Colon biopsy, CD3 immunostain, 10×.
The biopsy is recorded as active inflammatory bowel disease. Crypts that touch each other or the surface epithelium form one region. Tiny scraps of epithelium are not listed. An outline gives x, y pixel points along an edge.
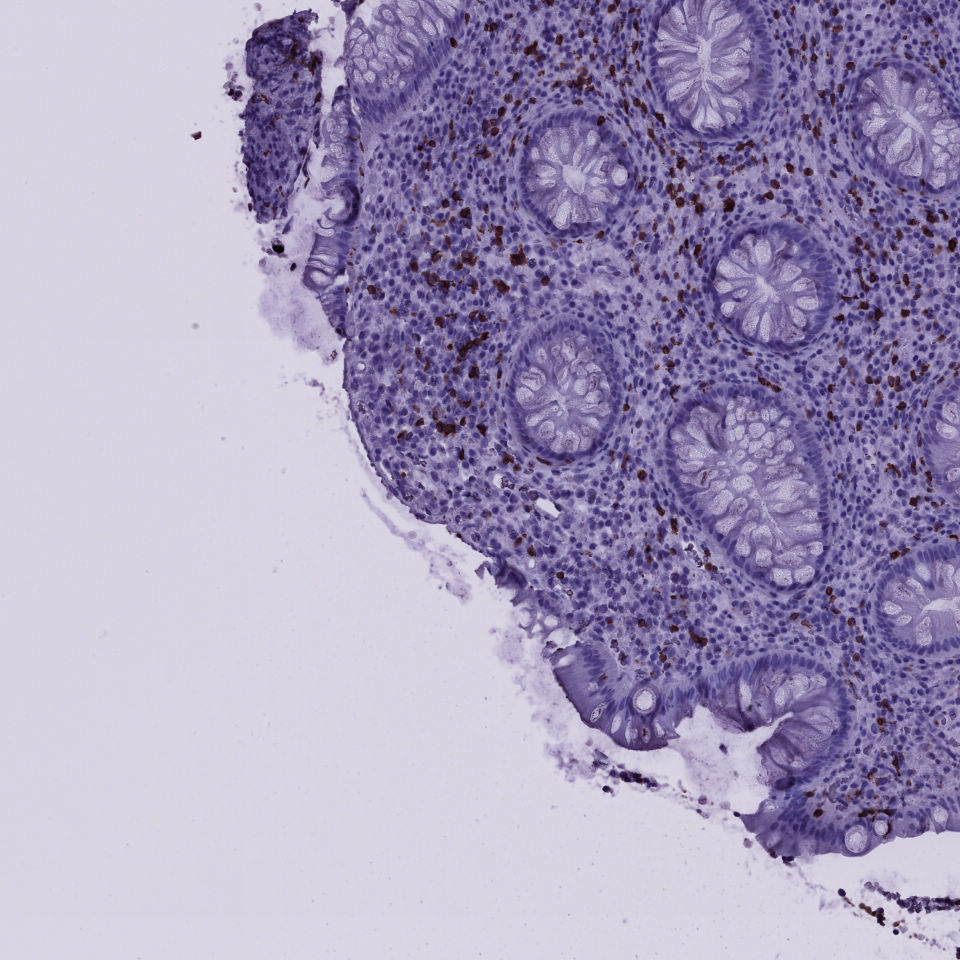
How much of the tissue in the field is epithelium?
About 35%.
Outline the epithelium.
(473, 0) (390, 0) (373, 10) (370, 25) (357, 14) (359, 0) (344, 7) (343, 82) (329, 112) (320, 115) (318, 134) (325, 150) (320, 165) (334, 174) (317, 185) (320, 201) (338, 199) (343, 206) (336, 213) (328, 207) (312, 222) (302, 283) (341, 333) (349, 327) (350, 286) (337, 280) (348, 274) (360, 237) (365, 149) (410, 110) (454, 53)
(583, 108) (555, 112) (535, 125) (519, 162) (523, 211) (559, 238) (606, 228) (627, 208) (636, 185) (620, 134)
(667, 0) (647, 40) (648, 73) (661, 107) (696, 139) (747, 133) (765, 112) (777, 78) (776, 48) (752, 0)
(863, 70) (850, 84) (849, 117) (872, 172) (919, 195) (959, 190) (959, 103) (932, 73) (901, 60)
(765, 222) (741, 231) (711, 260) (711, 311) (720, 324) (764, 351) (806, 349) (835, 310) (835, 263) (824, 243) (801, 226)
(559, 316) (527, 330) (505, 397) (523, 448) (572, 464) (594, 457) (613, 434) (623, 404) (620, 353) (599, 329)
(957, 371) (940, 387) (931, 400) (918, 438) (918, 447) (930, 480) (938, 490) (959, 504) (959, 371)
(695, 394) (665, 430) (668, 481) (728, 562) (773, 591) (803, 594) (832, 546) (831, 462) (786, 394) (743, 384)
(483, 564) (497, 587) (512, 593) (510, 602) (522, 617) (518, 628) (538, 644) (581, 722) (618, 748) (667, 749) (700, 709) (738, 734) (774, 728) (757, 748) (767, 796) (742, 817) (769, 856) (861, 859) (898, 840) (959, 834) (959, 786) (884, 813) (844, 816) (819, 803) (815, 787) (842, 761) (857, 720) (847, 684) (826, 663) (782, 650) (733, 660) (692, 678) (634, 678) (602, 635) (572, 623) (558, 596) (536, 588) (506, 562)
(959, 540) (917, 550) (878, 581) (876, 627) (897, 650) (925, 657) (959, 653)